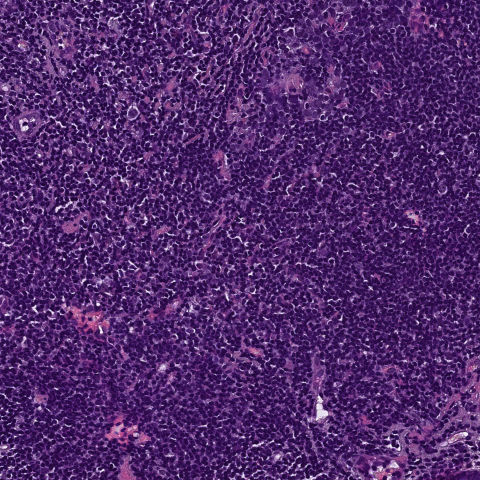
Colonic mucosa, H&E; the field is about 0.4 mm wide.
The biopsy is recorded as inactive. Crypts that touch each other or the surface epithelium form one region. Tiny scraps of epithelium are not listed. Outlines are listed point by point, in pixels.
There is no epithelium in this field.